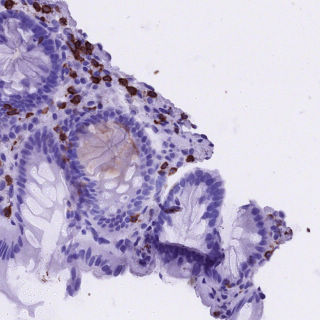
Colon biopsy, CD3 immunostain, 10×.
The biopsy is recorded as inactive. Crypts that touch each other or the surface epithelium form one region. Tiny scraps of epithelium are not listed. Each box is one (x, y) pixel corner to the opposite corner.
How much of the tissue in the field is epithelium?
About 60%.
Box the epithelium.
(0, 107) to (156, 308)
(0, 9) to (61, 116)
(147, 169) to (270, 291)
(225, 292) to (264, 319)